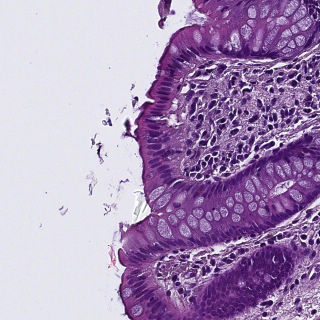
Colonic mucosa, H&E; the field is about 0.3 mm wide.
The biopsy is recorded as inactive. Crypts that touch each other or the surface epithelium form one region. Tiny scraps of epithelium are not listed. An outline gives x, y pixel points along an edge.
Epithelium:
319,0 193,0 201,18 172,36 160,59 160,79 136,120 150,212 128,230 118,256 119,295 130,319 233,319 269,297 313,255 294,242 267,246 180,305 154,277 154,264 165,254 262,234 319,198 319,129 232,177 193,181 182,172 184,133 172,123 181,89 202,60 285,63 319,40
Epithelium makes up about 55% of the tissue, in 1 region, 1 cut by the border.